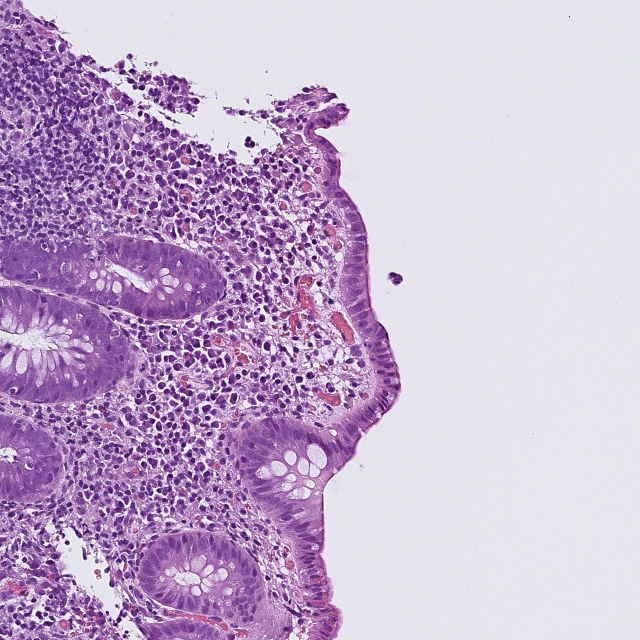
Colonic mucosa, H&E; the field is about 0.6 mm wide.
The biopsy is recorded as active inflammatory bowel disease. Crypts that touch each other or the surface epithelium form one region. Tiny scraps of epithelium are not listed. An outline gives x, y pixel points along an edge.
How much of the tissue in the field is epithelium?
About 30%.
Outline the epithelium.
343,103 314,116 306,126 305,136 322,157 321,187 343,221 340,293 366,347 374,372 374,389 363,403 325,429 284,417 266,418 249,426 237,447 237,465 246,488 292,546 302,601 313,624 306,639 334,639 342,622 331,602 333,589 322,556 324,489 353,458 360,440 393,407 402,390 388,333 372,305 367,229 357,206 340,184 338,151 330,140 316,132 338,126 347,118 349,111
0,252 2,269 16,280 156,321 204,312 225,287 219,269 205,258 168,243 125,236 46,247 26,240
0,287 0,330 13,335 40,330 55,345 27,349 0,339 1,393 20,401 68,404 112,389 134,370 127,340 98,312 25,288
0,415 0,497 24,502 47,494 63,472 58,446 29,421
144,558 141,586 165,606 247,625 273,614 257,564 220,535 176,532 161,538
140,629 143,639 226,639 217,629 198,619 148,624